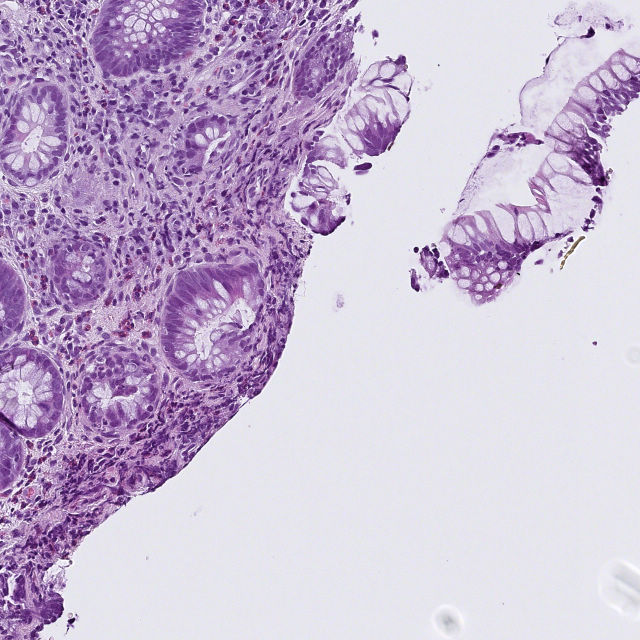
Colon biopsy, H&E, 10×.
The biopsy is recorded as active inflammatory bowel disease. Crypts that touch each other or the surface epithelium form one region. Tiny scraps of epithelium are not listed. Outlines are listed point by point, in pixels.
Epithelium:
(53, 84) (21, 92) (3, 131) (0, 167) (22, 185) (42, 183) (61, 163) (69, 144) (67, 101)
(91, 39) (102, 70) (118, 78) (182, 62) (200, 41) (205, 0) (106, 0)
(222, 116) (205, 116) (190, 125) (174, 153) (179, 166) (192, 174) (200, 174) (222, 157) (234, 137) (231, 123)
(340, 33) (315, 38) (294, 70) (292, 92) (304, 110) (320, 102) (324, 93) (338, 83) (340, 72) (352, 60) (353, 46)
(403, 55) (372, 63) (360, 78) (357, 89) (364, 96) (347, 111) (341, 130) (343, 140) (359, 158) (390, 151) (410, 116) (412, 85) (400, 87) (395, 82) (408, 73)
(639, 56) (621, 49) (572, 90) (544, 132) (542, 143) (550, 152) (528, 179) (536, 203) (503, 207) (513, 222) (513, 239) (504, 236) (487, 211) (456, 217) (446, 225) (438, 243) (426, 245) (419, 253) (419, 262) (430, 278) (451, 279) (475, 306) (495, 301) (531, 253) (574, 231) (569, 227) (550, 235) (544, 214) (551, 213) (545, 187) (555, 176) (595, 188) (591, 198) (594, 206) (581, 227) (585, 232) (594, 228) (595, 215) (604, 204) (603, 189) (610, 183) (610, 172) (600, 160) (601, 142) (610, 130) (609, 120) (638, 96)
(85, 240) (60, 244) (52, 255) (54, 283) (62, 296) (78, 307) (95, 302) (109, 277) (106, 259) (94, 244)
(317, 130) (304, 145) (306, 162) (302, 180) (298, 184) (299, 189) (289, 194) (289, 204) (295, 213) (300, 214) (301, 225) (315, 234) (326, 236) (341, 225) (346, 217) (336, 202) (330, 199) (332, 191) (338, 188) (337, 181) (326, 167) (316, 165) (315, 162) (327, 161) (344, 169) (348, 165) (348, 159) (338, 145) (327, 144) (329, 136) (324, 131)
(31, 348) (16, 347) (0, 356) (0, 491) (17, 479) (24, 460) (13, 435) (32, 439) (47, 435) (65, 406) (58, 370) (47, 356)
(1, 258) (0, 346) (20, 328) (27, 304) (22, 280) (16, 271)
(134, 353) (109, 357) (84, 378) (80, 406) (92, 426) (126, 431) (153, 416) (160, 397) (160, 380)
(253, 262) (197, 266) (178, 277) (163, 312) (160, 344) (170, 364) (193, 382) (228, 378) (246, 359) (267, 290); excluding (218, 320) (218, 325) (210, 332) (209, 335) (211, 343) (209, 355) (206, 358) (202, 358) (196, 347) (196, 332) (201, 328) (208, 327) (213, 321)
Epithelium makes up about 35% of the tissue, in 12 regions, 5 cut by the border.